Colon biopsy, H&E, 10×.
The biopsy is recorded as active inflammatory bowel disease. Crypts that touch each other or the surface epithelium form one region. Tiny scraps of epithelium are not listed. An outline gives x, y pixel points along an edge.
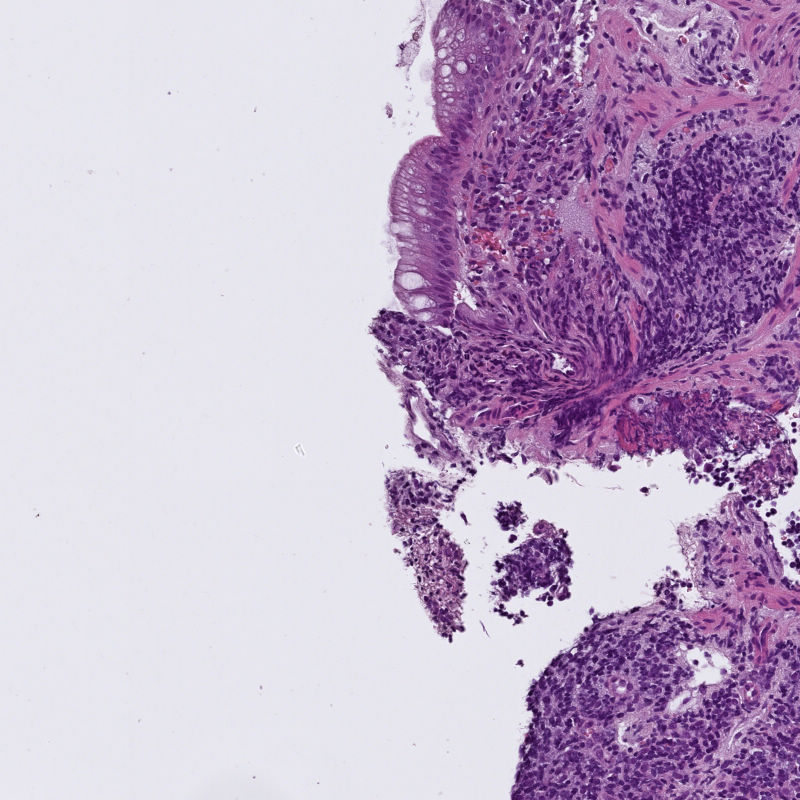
Epithelium:
448,0 431,29 438,133 410,149 390,187 390,233 399,255 392,292 413,324 495,333 511,319 462,277 458,206 464,171 520,51 500,8
Epithelium makes up about 10% of the tissue, in 1 region, 1 cut by the border.